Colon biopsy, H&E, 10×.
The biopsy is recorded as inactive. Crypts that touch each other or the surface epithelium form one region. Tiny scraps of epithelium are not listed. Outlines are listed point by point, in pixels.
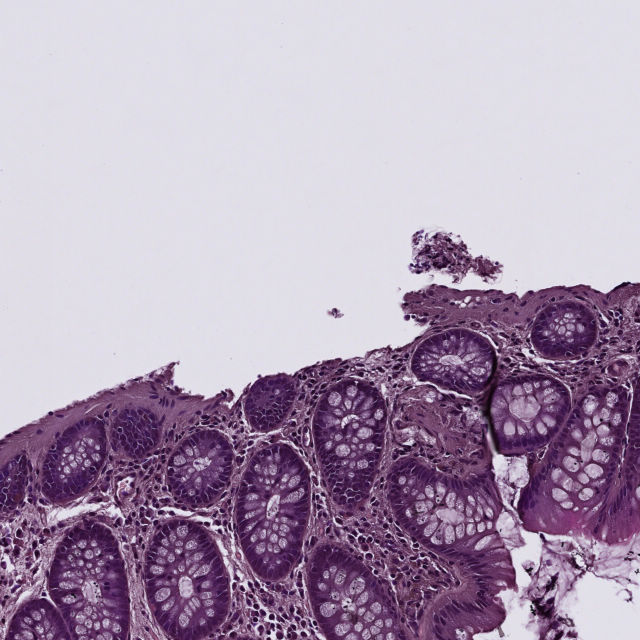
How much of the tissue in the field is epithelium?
About 55%.
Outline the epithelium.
(283, 373) (263, 377) (248, 390) (244, 412) (250, 425) (258, 431) (266, 433) (279, 428) (293, 408) (298, 390) (293, 379)
(639, 377) (631, 402) (613, 383) (587, 386) (573, 401) (551, 376) (502, 377) (493, 347) (472, 331) (450, 329) (426, 339) (412, 359) (415, 376) (477, 396) (498, 450) (519, 455) (550, 448) (518, 496) (516, 484) (500, 477) (492, 462) (464, 475) (440, 473) (409, 457) (395, 463) (386, 487) (398, 524) (453, 566) (461, 585) (428, 611) (423, 636) (413, 636) (385, 583) (345, 547) (324, 543) (306, 575) (326, 639) (478, 639) (499, 628) (507, 615) (502, 593) (517, 582) (499, 529) (502, 515) (529, 532) (596, 540) (607, 548) (639, 535)
(345, 379) (323, 393) (312, 434) (327, 492) (344, 512) (355, 515) (365, 509) (386, 445) (390, 412) (377, 388)
(579, 302) (556, 302) (539, 314) (531, 329) (531, 340) (540, 353) (550, 359) (563, 360) (583, 355) (591, 348) (598, 332) (597, 321) (590, 309)
(25, 450) (0, 468) (0, 520) (12, 514) (24, 499) (32, 467)
(164, 423) (142, 405) (122, 410) (109, 430) (93, 416) (76, 420) (55, 433) (41, 463) (42, 492) (57, 505) (80, 498) (96, 481) (110, 448) (127, 459) (141, 459) (159, 445)
(214, 430) (199, 430) (185, 438) (167, 463) (170, 490) (176, 499) (192, 508) (214, 503) (229, 487) (234, 472) (232, 448) (225, 436)
(285, 444) (268, 445) (251, 456) (235, 500) (241, 549) (257, 575) (269, 581) (294, 568) (311, 516) (310, 474)
(108, 529) (85, 521) (66, 532) (50, 565) (52, 600) (23, 603) (5, 639) (130, 639) (128, 574)
(178, 517) (162, 524) (150, 540) (142, 579) (149, 608) (164, 633) (173, 639) (203, 639) (228, 613) (230, 576) (210, 533) (197, 521)